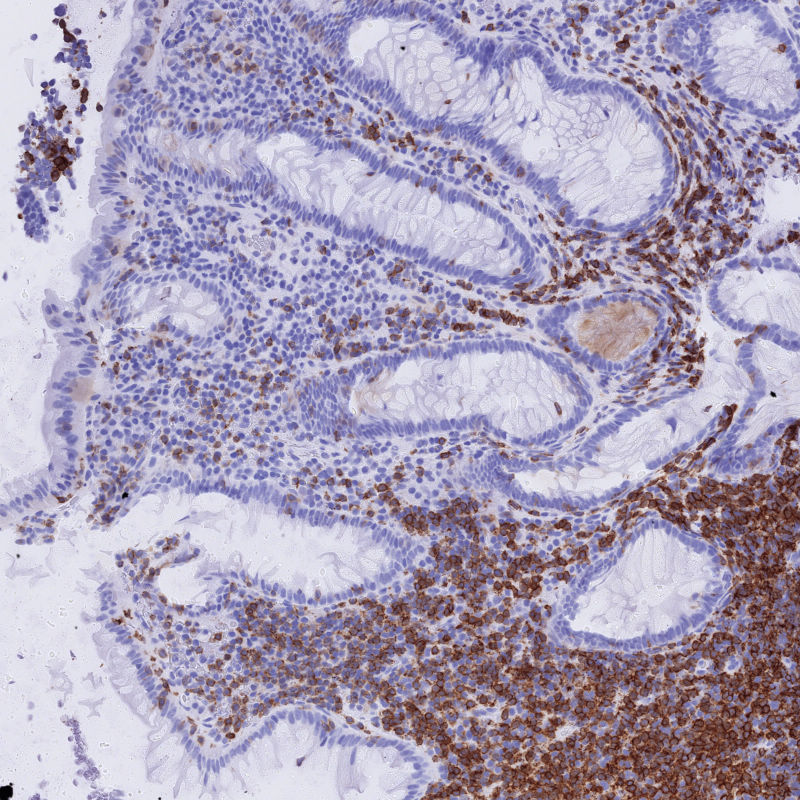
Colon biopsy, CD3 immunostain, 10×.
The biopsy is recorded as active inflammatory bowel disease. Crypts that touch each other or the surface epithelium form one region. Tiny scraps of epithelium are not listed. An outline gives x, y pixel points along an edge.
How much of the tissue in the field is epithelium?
About 40%.
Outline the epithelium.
527,236 473,192 424,175 360,140 293,120 184,117 166,100 151,68 173,0 133,0 128,38 105,90 87,203 95,215 88,241 70,264 77,288 69,300 47,288 40,304 57,351 39,423 49,460 1,485 0,532 30,513 64,504 80,486 83,412 102,362 95,324 116,331 157,310 151,331 209,350 222,345 237,322 228,292 186,270 150,274 120,265 134,220 133,171 151,171 203,193 245,194 307,230 372,246 476,287 523,293 538,285 544,274; excluding 335,169 343,171 340,176 352,190 352,195 341,212 336,212 333,206 333,196 338,184 329,174; excluding 305,143 304,146 289,147 279,152 275,152 271,165 268,165 266,160 263,158 261,159 257,153 257,149 268,140 270,140 272,144 277,144 280,141 281,135 284,133 295,135
273,0 343,83 419,134 485,155 567,226 633,236 674,192 669,136 630,88 569,74 534,44 467,32 421,1; excluding 502,136 509,130 513,131 515,128 518,128 522,134 534,125 540,130 549,128 553,132 557,155 554,159 545,161 528,160 522,153 522,145 519,139 511,134 504,139; excluding 642,124 646,128 646,132 640,137 642,139 648,138 652,141 652,152 640,159 634,159 630,164 630,168 636,174 647,172 650,175 657,170 662,173 658,179 643,182 641,188 629,200 625,195 625,189 622,187 617,190 611,180 611,171 605,164 606,153 614,137 622,141 628,132 636,134 639,125; excluding 363,22 369,23 370,20 382,19 389,24 391,29 401,24 405,26 405,30 400,34 397,45 398,53 394,57 392,67 384,59 379,47 369,50 364,55 362,63 357,63 350,56 349,40 361,28
665,25 665,53 721,104 771,122 799,114 799,55 766,6 708,0; excluding 752,29 754,36 753,46 741,46 735,44 719,45 717,43 717,40 723,34 721,31 722,27 735,31 743,25 746,25
23,186 16,196 22,226 29,239 43,242 50,237 48,209 36,191
799,262 790,254 749,253 712,275 707,306 739,335 733,367 725,374 730,391 720,407 706,404 697,410 697,390 687,385 624,408 573,452 528,458 501,450 474,456 454,472 454,484 466,492 496,493 530,509 577,513 626,495 637,483 628,471 641,460 650,472 663,470 712,433 718,442 709,465 719,475 741,476 763,466 784,429 799,427 799,416 780,405 791,377 766,368 771,350 799,355; excluding 556,487 550,487 546,493 536,490 527,491 516,478 516,475 518,473 525,473 535,476 541,470 546,470 554,474; excluding 576,490 578,483 584,478 580,473 585,468 591,468 599,471 601,473 601,478 612,472 618,472 621,474 623,479 618,485 601,490 601,493 598,495 595,493 594,488 580,491; excluding 785,272 787,275 784,280 791,284 786,295 779,294 767,306 768,316 765,319 755,321 749,317 746,304 744,302 741,304 737,302 738,295 735,288 745,283 744,277 754,271 760,275 772,270
593,396 554,353 491,337 402,347 308,379 283,407 283,425 335,441 483,432 528,449 571,433; excluding 534,379 535,384 530,388 538,401 538,406 536,408 521,405 516,410 509,411 502,410 497,405 488,411 482,410 480,403 492,395 497,395 500,397 501,394 499,389 501,387 505,389 506,395 511,392 516,394 521,384 528,385 530,379; excluding 421,368 420,376 407,385 396,384 391,386 388,384 401,365 407,361 413,361; excluding 498,354 500,356 498,364 491,370 486,371 484,374 487,379 484,391 480,393 475,400 470,401 469,398 472,395 472,392 465,390 461,385 454,382 454,377 460,372 459,363 461,357 465,356 471,360 474,356 486,355 489,353
668,334 663,309 639,291 563,302 537,321 543,335 574,362 608,374 633,371
140,494 142,498 157,495 160,502 156,512 160,514 176,489 178,505 185,497 191,503 201,494 218,493 239,505 248,516 245,527 253,535 263,514 293,527 317,527 326,533 336,530 339,540 349,529 357,546 356,552 344,560 334,551 328,554 340,588 334,590 329,586 324,591 316,586 308,595 303,574 297,573 288,584 270,579 278,570 276,566 263,574 257,570 251,575 250,564 243,562 239,551 231,553 224,562 206,552 203,543 192,543 191,533 185,531 181,548 151,565 143,587 168,615 191,620 221,616 241,586 306,609 345,604 390,585 407,573 424,552 420,540 368,516 307,505 297,495 267,481 230,482 167,463 151,474; excluding 199,560 194,579 203,587 188,603 170,602 157,585 159,573 165,568 175,568
182,518 184,522 192,526 200,525 203,522 205,528 213,528 215,530 217,528 215,523 219,519 227,519 223,510 216,512 209,510 198,511 191,506 189,507 188,513
83,570 86,578 98,583 93,594 97,603 92,608 94,615 83,610 79,617 86,625 91,623 100,625 100,628 90,636 96,653 102,660 104,671 109,674 108,681 131,713 149,728 145,735 148,743 144,752 145,777 148,782 159,784 163,782 164,779 160,777 165,770 166,759 159,759 156,756 156,750 167,739 174,736 177,738 176,745 183,748 182,757 171,766 173,769 171,773 177,774 172,788 172,796 175,799 183,782 187,790 199,784 202,795 208,793 211,799 219,799 222,791 227,793 229,785 224,786 220,782 221,772 224,769 228,770 232,780 238,780 241,789 247,792 249,789 239,771 239,761 242,760 248,764 249,753 258,761 261,760 263,742 269,740 275,757 274,766 282,767 279,752 285,748 285,745 281,744 280,738 276,735 276,729 283,722 289,731 288,736 283,733 283,741 291,741 293,747 300,741 300,732 303,730 308,732 304,743 310,745 297,760 298,767 302,767 310,758 324,749 327,751 324,765 328,767 332,751 335,748 338,749 335,767 336,791 339,799 345,799 345,795 351,790 362,793 367,785 364,769 358,762 358,753 361,749 366,750 366,758 367,755 371,756 376,752 383,763 388,762 391,769 397,769 396,773 402,779 397,781 394,776 388,775 390,784 386,790 387,794 403,790 404,794 396,799 418,799 424,793 431,780 431,765 411,744 395,737 348,730 328,716 307,706 276,711 226,749 209,746 194,721 181,709 168,683 157,672 140,637 133,629 128,618 127,595 118,578 112,573 105,572 100,566
725,560 685,528 647,519 569,587 549,635 563,645 618,651 666,645 712,613 726,588; excluding 605,589 607,594 606,598 608,601 608,606 604,612 597,614 595,616 595,619 599,620 604,624 607,624 609,620 606,617 606,614 608,611 613,609 615,611 615,616 613,619 618,619 622,621 620,627 616,631 612,632 610,636 606,636 599,632 590,631 588,629 573,629 571,627 571,622 576,618 576,616 580,613 582,609 589,605 590,597 601,589; excluding 657,532 664,544 663,555 665,564 663,575 659,578 654,576 652,581 658,586 673,583 675,577 679,577 680,581 670,595 659,605 650,606 646,616 633,624 631,619 638,610 637,597 645,589 645,586 639,577 633,581 629,578 627,563 636,545 645,543 647,533 650,533 651,541 653,542 655,539 654,533